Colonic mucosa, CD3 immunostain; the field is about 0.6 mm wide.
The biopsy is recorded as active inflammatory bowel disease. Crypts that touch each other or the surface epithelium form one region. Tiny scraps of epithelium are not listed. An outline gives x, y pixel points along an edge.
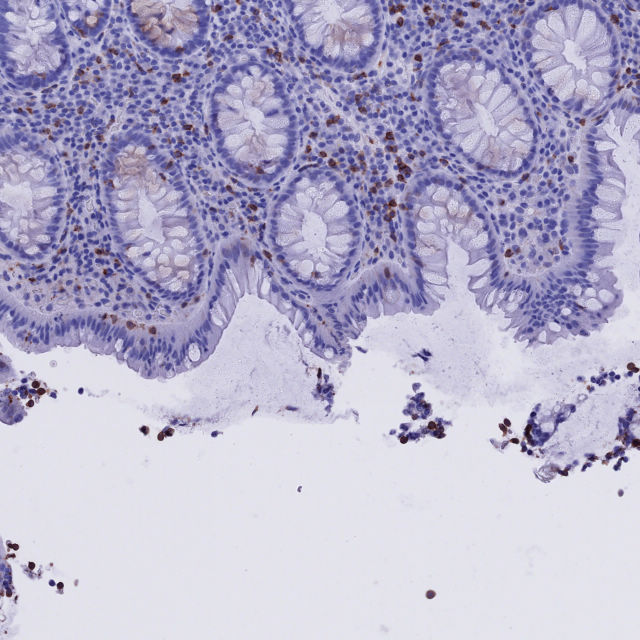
Epithelium makes up about 50% of the tissue, in 10 regions, 7 cut by the border.
Epithelium:
617,33 586,0 549,0 528,15 521,47 542,90 585,124 579,185 564,212 572,256 547,273 513,272 488,214 447,175 420,173 402,204 410,271 380,265 348,284 362,243 358,207 338,176 309,167 273,205 268,238 283,270 319,298 324,324 279,284 260,251 236,241 219,253 204,307 183,323 145,328 95,310 45,315 0,282 0,333 26,353 82,346 147,379 169,379 210,360 241,301 254,296 271,307 272,320 289,325 301,347 334,362 350,353 350,342 369,319 438,310 454,289 449,267 456,246 466,256 466,285 489,315 501,314 505,329 527,349 586,337 624,297 612,261 628,199 616,136 634,144 639,156 639,99 621,87
1,67 25,89 51,85 71,62 63,24 94,37 107,24 112,0 59,0 58,6 54,0 0,0
125,0 132,29 152,50 177,58 203,45 211,22 207,0
251,59 236,64 212,91 209,121 222,160 245,181 268,184 291,164 298,119 278,73
282,0 300,43 323,63 355,71 376,59 384,33 378,0
453,51 431,66 425,103 439,136 479,171 499,179 522,175 539,146 529,102 500,64 475,49
12,131 0,138 0,242 19,259 38,262 62,228 66,184 46,145
120,135 101,165 115,247 145,284 185,309 204,289 208,248 200,211 182,172 149,137
0,389 0,421 8,425 21,423 26,414 24,407 17,399
0,537 0,600 11,595 10,590 13,582 12,569 7,561 3,542